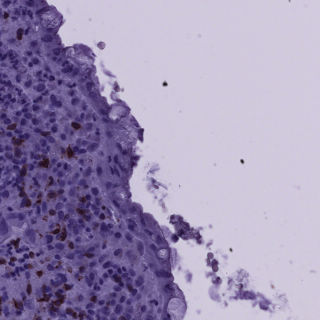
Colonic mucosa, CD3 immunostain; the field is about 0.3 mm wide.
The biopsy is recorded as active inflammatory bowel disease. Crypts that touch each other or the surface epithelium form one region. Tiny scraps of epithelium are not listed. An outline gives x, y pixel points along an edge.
Epithelium makes up about 20% of the tissue, in 1 region, 1 cut by the border.
Epithelium:
(24, 0) (24, 6) (37, 19) (45, 55) (89, 99) (94, 113) (106, 128) (105, 142) (93, 162) (91, 185) (113, 206) (128, 231) (138, 239) (144, 264) (154, 283) (158, 319) (185, 319) (188, 303) (175, 281) (175, 251) (163, 227) (132, 201) (130, 178) (140, 160) (136, 145) (144, 141) (144, 129) (132, 114) (131, 107) (115, 90) (109, 98) (102, 94) (91, 52) (81, 44) (62, 42) (59, 32) (64, 17) (46, 0)